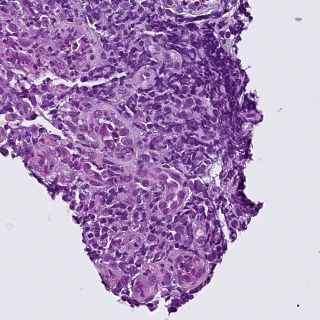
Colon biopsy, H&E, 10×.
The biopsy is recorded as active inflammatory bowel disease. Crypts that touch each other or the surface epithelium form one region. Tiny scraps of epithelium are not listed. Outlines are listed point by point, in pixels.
There is no epithelium in this field.